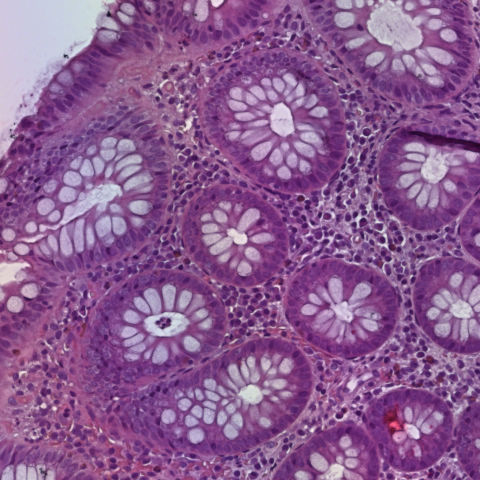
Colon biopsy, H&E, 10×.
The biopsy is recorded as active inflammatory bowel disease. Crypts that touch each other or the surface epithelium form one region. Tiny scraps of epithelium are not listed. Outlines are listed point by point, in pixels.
Epithelium:
285,0 115,0 0,160 0,265 20,266 0,285 0,479 101,479 73,451 11,435 4,388 69,278 160,230 174,157 143,84 164,63 256,30
255,53 203,91 200,121 214,144 260,185 290,193 320,188 347,150 334,86 313,59 300,53
298,0 356,76 402,104 453,98 475,67 469,0; excluding 373,14 377,10 399,10 414,22 421,36 420,43 411,49 397,49 379,41 370,30
402,128 379,155 384,201 402,222 424,232 446,225 468,206 459,235 479,261 479,137 453,119
205,190 181,221 182,242 189,255 212,277 249,287 272,277 287,258 290,245 278,213 238,186
73,353 73,381 107,431 206,458 249,451 287,429 314,384 305,355 279,338 251,340 154,383 213,353 226,330 213,290 187,272 142,270 117,287
305,267 291,281 284,302 289,322 305,341 329,355 353,359 374,352 392,335 401,303 383,275 334,259
430,261 419,272 413,291 420,326 435,344 452,353 479,352 479,268 454,257
479,403 466,409 455,427 450,408 424,390 393,390 369,407 364,431 343,423 321,432 293,452 273,479 379,479 382,457 396,469 417,472 433,465 451,445 464,471 479,479
Epithelium makes up about 65% of the tissue, in 9 regions, 5 cut by the border.